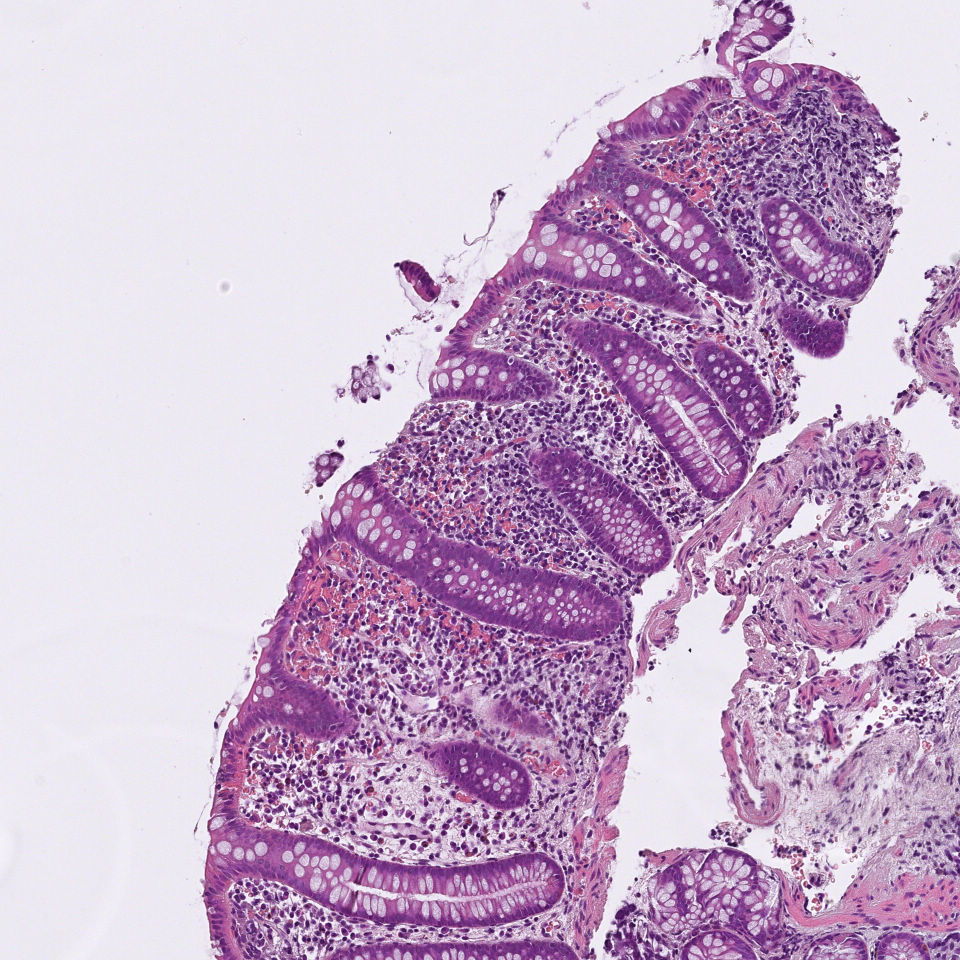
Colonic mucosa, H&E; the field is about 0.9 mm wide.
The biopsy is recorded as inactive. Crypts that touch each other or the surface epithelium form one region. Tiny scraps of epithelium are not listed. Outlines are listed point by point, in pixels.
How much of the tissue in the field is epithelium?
About 35%.
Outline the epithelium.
874,106 851,78 831,68 762,59 789,35 795,19 778,0 743,1 715,45 715,61 730,75 703,75 670,88 598,134 588,159 547,198 527,239 449,332 428,378 432,399 507,406 554,392 551,378 531,363 478,347 479,335 507,299 535,280 607,291 683,315 694,309 693,300 667,275 608,235 569,219 577,205 594,197 615,204 660,251 712,290 744,302 752,298 752,277 713,224 676,187 632,164 640,143 684,132 704,105 732,96 736,81 748,101 769,112 805,86 827,88 848,114 865,118
764,205 761,221 768,245 785,271 833,298 854,299 869,289 872,264 860,249 831,238 816,220 785,198
399,263 398,273 404,277 414,291 426,302 435,302 442,291 429,273 416,262 405,260
560,325 572,345 598,362 696,491 720,502 740,488 750,467 747,452 710,395 668,355 637,334 600,322
700,344 694,362 703,379 745,434 752,438 762,436 773,421 774,408 755,369 723,345 712,341
779,312 777,321 783,334 802,352 826,359 842,349 846,332 839,322 823,319 796,304 785,305
621,605 586,579 520,566 473,545 435,536 390,494 370,466 345,482 311,529 287,595 259,638 255,680 221,743 202,881 216,959 242,959 233,940 228,891 244,878 281,882 354,920 446,929 496,927 542,914 561,899 566,886 560,866 540,852 465,866 404,865 359,855 315,835 256,828 241,815 245,748 257,732 281,727 327,741 343,736 354,723 352,714 326,691 295,677 286,664 285,643 312,570 333,545 353,545 484,622 576,642 605,636 620,624
342,453 329,449 315,461 314,470 316,476 314,482 317,487 322,487 341,466 345,459
535,458 542,482 613,561 646,575 670,563 673,546 665,525 630,488 568,449
426,747 427,763 468,795 504,811 529,800 531,779 524,766 507,755 468,741
490,710 491,717 508,733 534,738 552,736 553,732 547,723 507,698 503,697 497,701
780,881 740,850 689,850 648,880 649,915 623,917 602,948 611,959 670,959 670,938 685,934 680,959 757,959 750,942 773,947 788,929
579,959 562,942 371,943 338,949 327,959
870,958 868,948 862,939 851,931 840,929 820,936 812,944 811,952 803,959
875,959 931,959 922,939 904,931 887,934 878,945